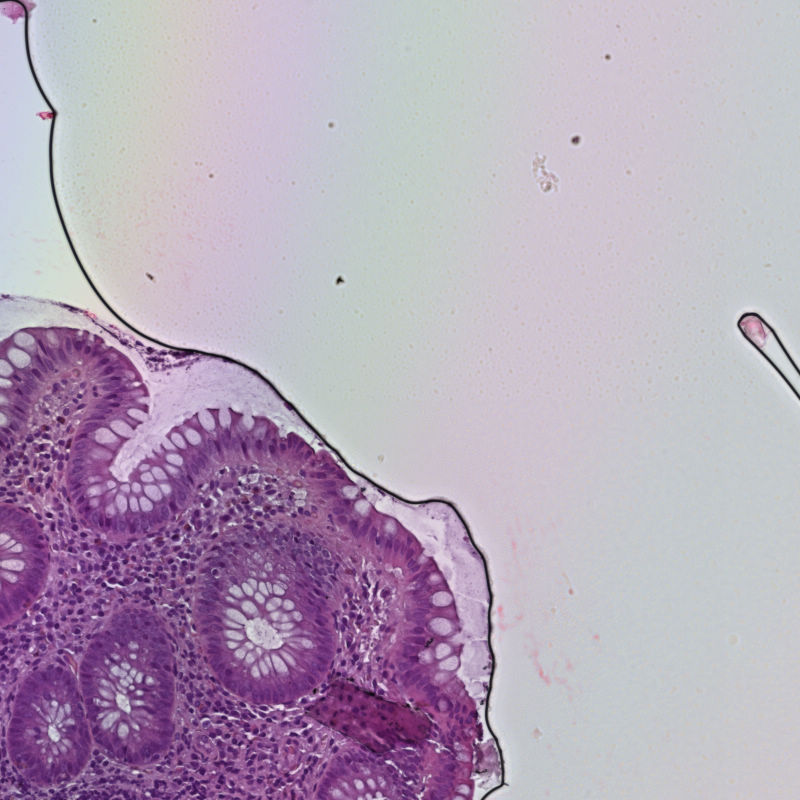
Colonic mucosa, H&E; the field is about 0.7 mm wide.
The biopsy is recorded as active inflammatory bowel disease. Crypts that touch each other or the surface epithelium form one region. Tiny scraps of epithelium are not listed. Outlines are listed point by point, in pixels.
Epithelium makes up about 20% of the tissue, in 3 regions, 2 cut by the border.
Epithelium:
(0, 344) (0, 464) (56, 376) (83, 372) (94, 382) (65, 477) (66, 498) (90, 530) (122, 540) (150, 533) (184, 512) (220, 469) (240, 464) (292, 476) (308, 490) (306, 518) (276, 529) (231, 528) (200, 571) (193, 620) (209, 667) (231, 693) (273, 706) (309, 694) (334, 659) (345, 594) (367, 585) (373, 570) (389, 575) (398, 593) (394, 674) (432, 720) (404, 749) (368, 738) (344, 747) (314, 799) (474, 798) (485, 733) (461, 677) (463, 624) (447, 579) (413, 533) (380, 511) (328, 452) (231, 407) (186, 419) (123, 478) (118, 458) (151, 398) (131, 360) (97, 335) (66, 326) (27, 327)
(0, 504) (0, 626) (33, 603) (50, 571) (50, 548) (41, 527) (29, 514)
(159, 615) (136, 606) (117, 611) (87, 649) (79, 684) (55, 663) (25, 677) (7, 741) (12, 761) (27, 778) (44, 787) (75, 778) (87, 764) (93, 740) (132, 767) (156, 762) (169, 748) (176, 728) (175, 660)